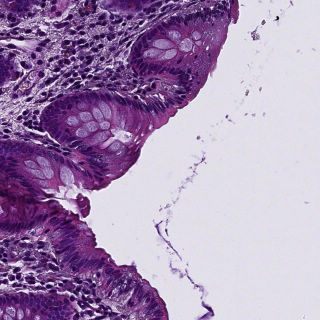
Colon biopsy, H&E, 10×.
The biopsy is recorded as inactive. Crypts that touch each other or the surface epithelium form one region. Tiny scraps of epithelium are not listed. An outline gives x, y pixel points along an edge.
Epithelium:
(238, 0) (210, 0) (157, 23) (138, 39) (129, 65) (138, 75) (159, 80) (149, 97) (89, 90) (51, 104) (41, 116) (42, 124) (76, 155) (74, 160) (37, 144) (0, 140) (0, 235) (43, 235) (65, 272) (95, 281) (127, 319) (170, 316) (155, 289) (98, 247) (84, 222) (91, 211) (89, 199) (77, 196) (77, 214) (67, 210) (57, 194) (68, 185) (91, 193) (128, 172) (152, 133) (206, 83) (238, 17)
(108, 6) (113, 10) (135, 12) (157, 0) (111, 0)
(0, 295) (0, 319) (71, 319) (74, 313) (70, 300) (57, 293)
Epithelium makes up about 55% of the tissue, in 3 regions, 3 cut by the border.